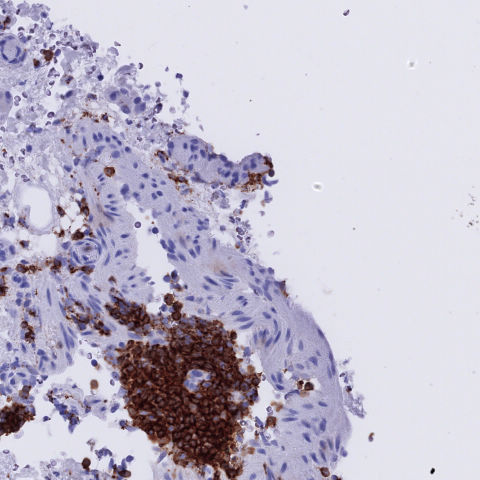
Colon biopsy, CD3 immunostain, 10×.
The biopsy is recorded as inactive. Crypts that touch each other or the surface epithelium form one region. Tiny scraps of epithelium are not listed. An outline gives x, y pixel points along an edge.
There is no epithelium in this field.